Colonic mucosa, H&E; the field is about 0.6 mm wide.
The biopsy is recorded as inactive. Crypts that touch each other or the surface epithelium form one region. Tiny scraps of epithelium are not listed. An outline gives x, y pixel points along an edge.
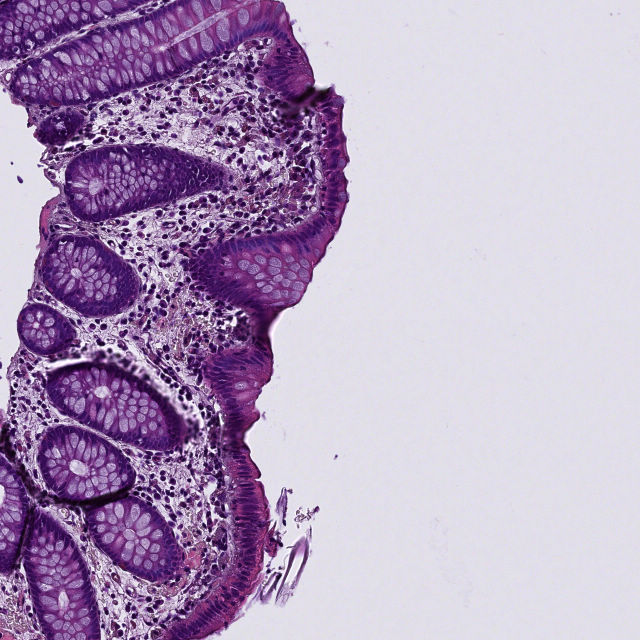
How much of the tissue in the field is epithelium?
About 55%.
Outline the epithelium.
0,0 0,62 23,60 7,88 25,105 89,105 175,79 242,44 261,41 267,48 263,84 310,112 322,129 320,195 308,219 290,230 234,237 186,254 186,269 198,288 241,309 251,322 245,346 213,355 204,366 223,419 232,559 212,593 162,639 206,639 235,619 258,584 264,553 273,557 282,546 280,532 270,527 269,503 246,434 258,418 256,402 274,371 273,324 302,299 350,198 345,103 332,88 316,84 290,16 274,0 177,0 32,58 33,51 156,0
82,117 73,111 56,113 39,126 37,131 39,140 53,146 67,142 81,127
40,255 38,274 63,304 88,318 106,318 134,304 140,293 139,278 104,244 78,234 56,236
63,192 73,214 94,223 221,190 229,175 221,164 173,147 107,145 68,165
22,310 17,320 17,332 22,344 29,350 48,357 60,354 71,346 76,333 62,314 45,304 30,304
60,367 48,377 48,397 91,430 60,425 46,433 37,453 45,483 82,510 93,542 117,566 153,583 176,578 191,560 160,512 133,492 135,470 105,437 164,452 182,442 184,421 156,386 113,362
0,455 0,573 14,573 23,561 46,639 102,639 97,594 77,543 31,502 20,474